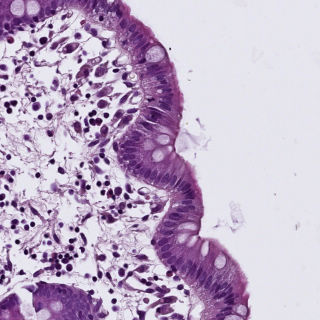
Colonic mucosa, H&E; the field is about 0.3 mm wide.
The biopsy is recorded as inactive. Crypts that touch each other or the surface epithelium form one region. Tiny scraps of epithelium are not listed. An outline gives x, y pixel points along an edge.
Epithelium makes up about 35% of the tissue, in 2 regions, 2 cut by the border.
Epithelium:
0,0 0,41 64,10 82,12 113,35 140,95 137,118 121,138 117,161 126,174 160,190 168,200 152,240 156,255 203,305 202,319 249,319 250,297 241,268 217,241 200,234 203,195 195,172 177,151 184,99 165,47 150,28 127,15 122,0
0,302 0,319 101,319 102,317 101,306 98,301 81,289 63,283 40,282 28,286 26,290 31,295 31,311 27,313 24,311 24,302 16,293